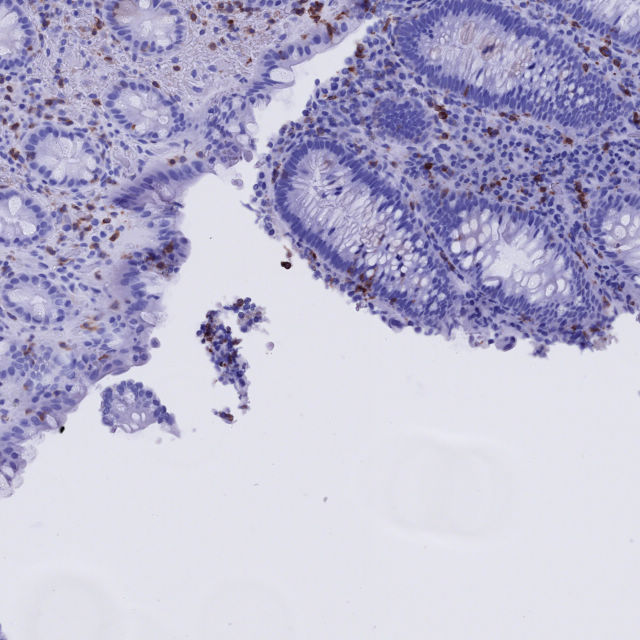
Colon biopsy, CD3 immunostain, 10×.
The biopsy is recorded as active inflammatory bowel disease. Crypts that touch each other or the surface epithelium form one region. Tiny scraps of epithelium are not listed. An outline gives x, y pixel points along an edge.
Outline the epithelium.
372,0 348,0 332,18 311,23 296,40 279,41 261,55 243,90 215,96 199,111 182,107 147,81 120,80 108,90 105,105 133,140 162,143 187,138 194,154 183,163 157,165 122,186 111,199 135,221 142,240 122,255 111,276 111,288 122,311 122,336 116,346 106,348 92,368 78,371 62,360 53,343 0,333 0,383 14,385 26,394 42,395 0,430 0,493 12,488 24,473 34,441 60,429 91,387 103,377 125,374 150,361 151,334 164,311 161,286 180,271 189,252 189,242 180,227 183,195 202,177 220,167 235,166 249,153 245,143 251,138 250,127 257,124 255,110 268,106 277,94 296,84 286,76 297,66 338,46 370,16
0,0 0,71 16,71 34,60 37,34 28,14 16,1
25,141 28,164 51,185 79,189 94,184 102,174 101,155 80,132 47,126 33,131
105,5 108,25 136,55 169,56 186,43 185,18 172,2 109,0
237,0 256,10 276,10 287,6 293,0
370,116 371,129 383,140 421,144 433,135 432,118 415,100 381,100
395,30 414,71 484,108 573,130 604,126 630,110 570,43 494,3 441,0
536,0 595,36 639,54 639,0
0,190 0,244 26,249 43,241 52,230 52,222 42,205 21,191
284,164 274,195 291,231 371,297 439,334 459,330 456,272 545,336 577,342 606,323 595,282 531,210 439,183 423,189 417,207 446,261 401,192 352,148 306,141
614,193 594,205 590,225 600,249 639,294 639,194
0,289 0,298 4,305 29,323 39,326 60,326 75,317 73,299 40,274 26,272 17,274
101,398 101,419 111,428 140,432 156,424 167,432 176,431 174,419 154,392 140,382 123,380 107,388
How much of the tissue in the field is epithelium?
About 50%.